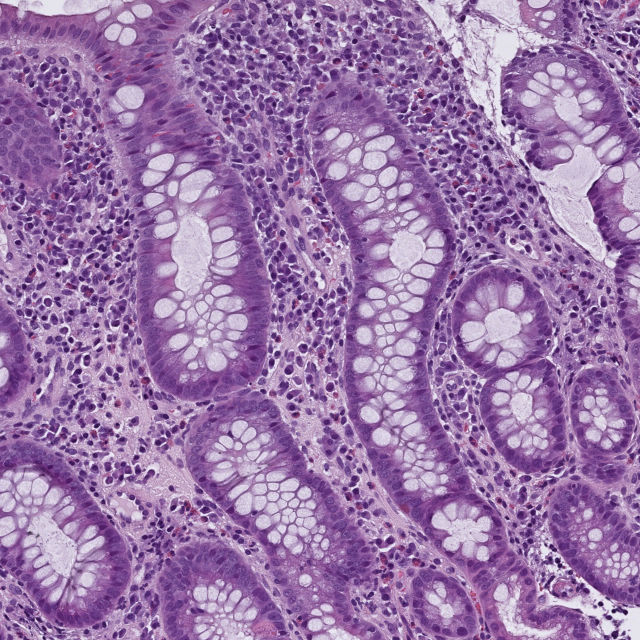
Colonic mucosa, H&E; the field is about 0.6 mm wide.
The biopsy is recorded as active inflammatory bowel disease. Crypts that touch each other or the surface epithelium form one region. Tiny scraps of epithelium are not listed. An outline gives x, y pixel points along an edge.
Epithelium makes up about 50% of the tissue, in 12 regions, 10 cut by the border.
Epithelium:
(0, 73) (0, 164) (23, 181) (39, 183) (57, 172) (56, 136) (44, 114)
(0, 2) (0, 41) (77, 50) (101, 79) (104, 123) (138, 220) (137, 310) (153, 378) (192, 402) (249, 384) (268, 349) (267, 269) (246, 191) (222, 155) (225, 139) (178, 82) (175, 63) (190, 23) (219, 0) (132, 0) (59, 15); excluding (186, 217) (199, 217) (207, 227) (211, 242) (211, 260) (206, 277) (195, 293) (189, 293) (179, 285) (180, 270) (174, 258) (174, 242)
(332, 84) (308, 126) (315, 169) (348, 236) (354, 289) (343, 378) (373, 470) (471, 582) (495, 639) (595, 639) (577, 612) (544, 604) (436, 413) (427, 353) (457, 250) (447, 207) (378, 94) (353, 81); excluding (510, 600) (512, 598) (516, 599) (513, 607) (512, 621) (515, 624) (523, 625) (539, 631) (551, 631) (552, 633) (546, 637) (538, 637) (534, 634) (529, 635) (525, 632) (521, 634) (515, 634) (509, 631) (504, 623) (504, 616) (507, 613) (506, 607) (509, 604); excluding (487, 521) (485, 529) (482, 529) (477, 534) (470, 531) (467, 535) (467, 539) (459, 541) (455, 548) (447, 544) (447, 540) (455, 536) (453, 532) (449, 531) (449, 528) (453, 525) (455, 521) (471, 521) (476, 525) (479, 524) (482, 520); excluding (398, 233) (408, 233) (420, 237) (425, 247) (422, 256) (409, 267) (400, 268) (392, 260) (391, 247) (396, 240) (394, 236)
(516, 0) (523, 23) (547, 42) (519, 49) (502, 69) (502, 114) (539, 170) (570, 162) (578, 147) (602, 167) (587, 196) (616, 256) (616, 314) (639, 399) (639, 209) (625, 202) (627, 167) (639, 172) (639, 133) (610, 74) (579, 42) (577, 1)
(0, 298) (0, 410) (24, 394) (32, 374) (23, 331)
(490, 267) (471, 278) (454, 303) (456, 350) (484, 380) (480, 411) (501, 455) (521, 471) (546, 472) (568, 444) (565, 402) (548, 359) (550, 312) (527, 277); excluding (511, 312) (519, 322) (518, 331) (505, 339) (493, 342) (492, 339) (498, 334) (498, 332) (493, 330) (487, 324) (487, 317) (498, 310)
(592, 368) (577, 379) (572, 390) (571, 425) (578, 439) (582, 470) (597, 483) (609, 486) (624, 476) (626, 469) (617, 461) (617, 455) (631, 442) (636, 418) (616, 374) (608, 368)
(0, 446) (0, 564) (52, 621) (79, 629) (104, 619) (132, 577) (123, 538) (55, 453) (28, 440); excluding (43, 515) (48, 515) (58, 529) (71, 541) (73, 561) (66, 573) (59, 571) (46, 558) (45, 544) (40, 542) (39, 536) (32, 530) (34, 521)
(214, 406) (190, 431) (186, 466) (263, 547) (305, 637) (388, 639) (351, 606) (351, 589) (371, 577) (374, 554) (328, 482) (308, 467) (278, 407) (258, 393)
(567, 481) (555, 491) (549, 510) (550, 533) (561, 555) (599, 593) (639, 607) (639, 533) (589, 484)
(166, 562) (158, 590) (170, 639) (292, 639) (281, 611) (231, 547) (196, 541)
(421, 571) (410, 591) (411, 610) (418, 622) (439, 637) (461, 639) (471, 635) (478, 620) (466, 591) (456, 580) (438, 571)